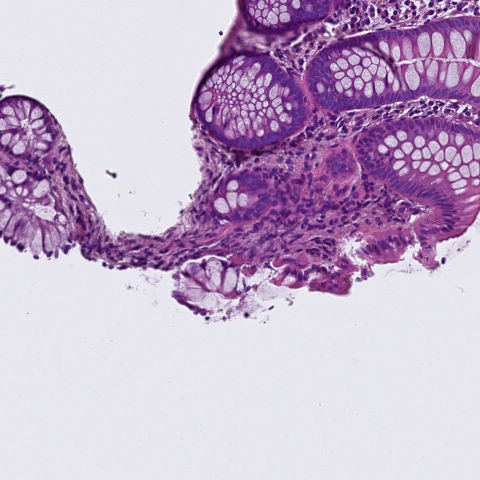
Colon biopsy, H&E, 10×.
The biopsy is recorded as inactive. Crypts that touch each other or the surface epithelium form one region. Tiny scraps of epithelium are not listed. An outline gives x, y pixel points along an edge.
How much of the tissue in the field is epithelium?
About 55%.
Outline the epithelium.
0,101 0,237 49,257 67,253 78,226 54,181 59,128 47,127 47,107 37,99
227,53 200,79 192,110 210,136 225,147 260,151 280,146 308,120 301,86 264,52
238,14 251,33 293,35 323,20 335,0 238,0
479,129 444,117 402,118 368,128 352,150 334,150 321,168 327,181 344,181 361,166 388,189 419,204 422,213 408,227 389,227 367,238 356,251 365,265 354,265 345,255 328,268 286,257 272,266 270,282 342,296 353,273 359,271 365,280 374,274 372,265 396,262 416,244 416,259 431,269 437,244 462,235 479,214
479,17 340,39 307,66 307,90 317,107 335,114 418,98 479,109
269,181 247,170 230,173 206,198 205,211 213,219 233,226 253,222 272,205
252,270 220,257 203,258 173,275 172,293 191,310 196,310 197,304 208,294 219,294 231,300 250,290 247,280 253,275